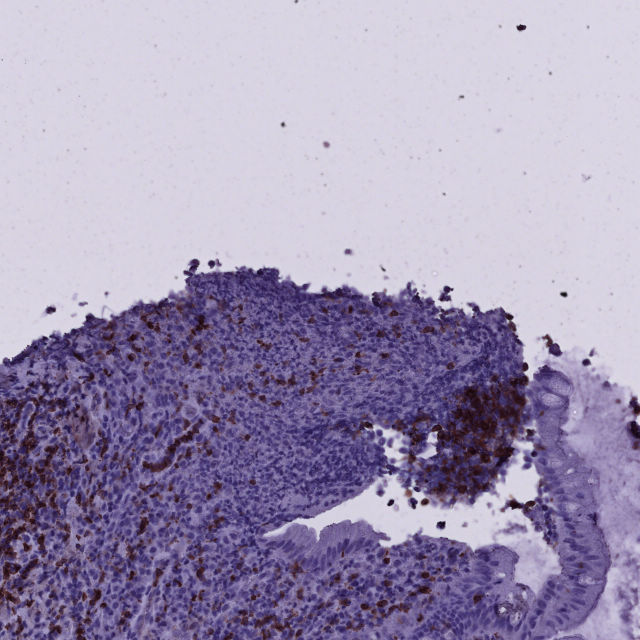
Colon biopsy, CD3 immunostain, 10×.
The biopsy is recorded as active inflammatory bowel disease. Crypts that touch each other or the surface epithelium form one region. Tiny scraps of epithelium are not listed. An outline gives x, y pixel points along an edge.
Epithelium makes up about 10% of the tissue, in 2 regions, 1 cut by the border.
Epithelium:
(568, 375) (545, 367) (528, 392) (530, 417) (542, 441) (536, 448) (536, 469) (561, 523) (559, 572) (550, 574) (536, 591) (520, 593) (514, 580) (518, 563) (512, 546) (483, 547) (476, 552) (471, 569) (431, 599) (422, 623) (402, 639) (469, 639) (482, 632) (549, 639) (581, 627) (598, 609) (612, 566) (611, 546) (601, 520) (602, 475) (591, 452) (567, 445) (571, 433) (565, 426) (572, 405) (579, 401)
(379, 543) (379, 535) (370, 526) (350, 521) (329, 525) (319, 532) (294, 524) (278, 535) (255, 535) (257, 541) (276, 552) (291, 567) (312, 575) (320, 575) (345, 559) (370, 552)